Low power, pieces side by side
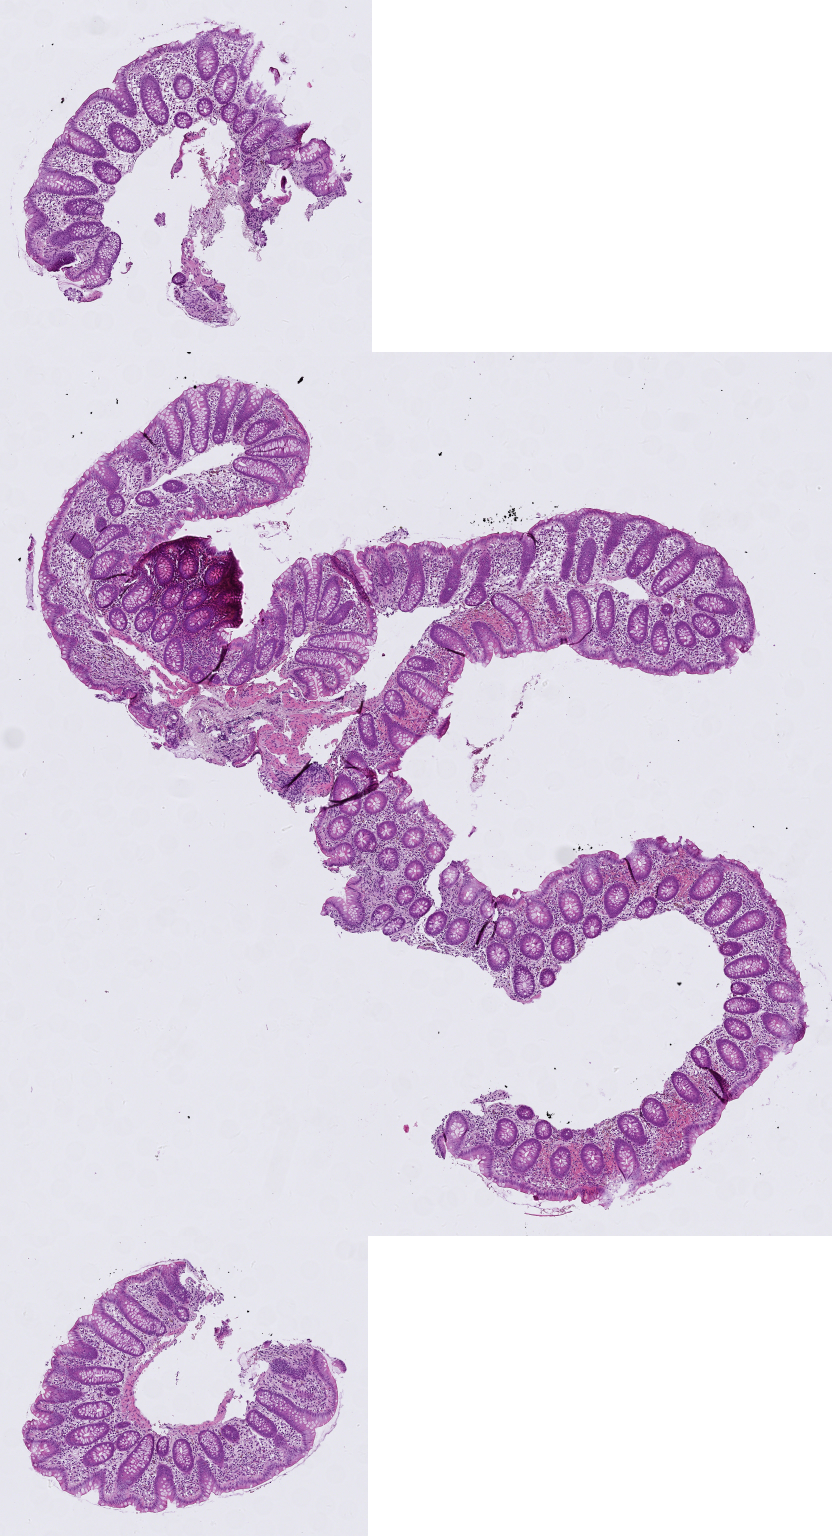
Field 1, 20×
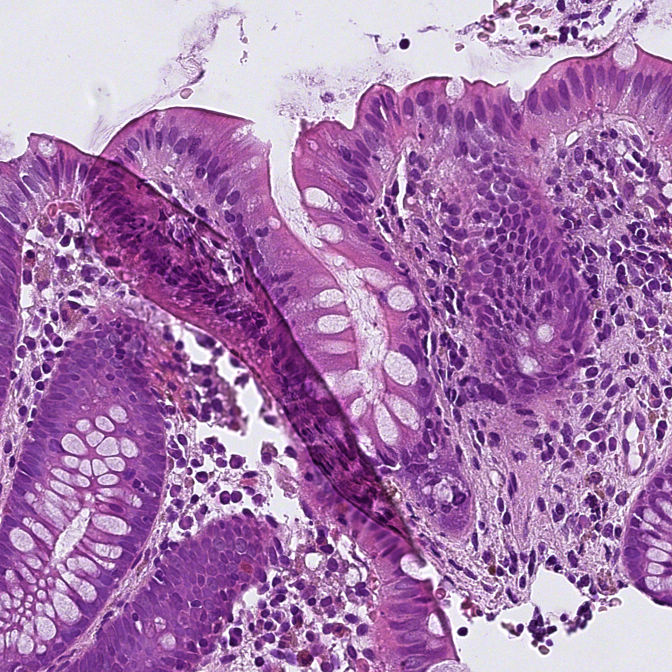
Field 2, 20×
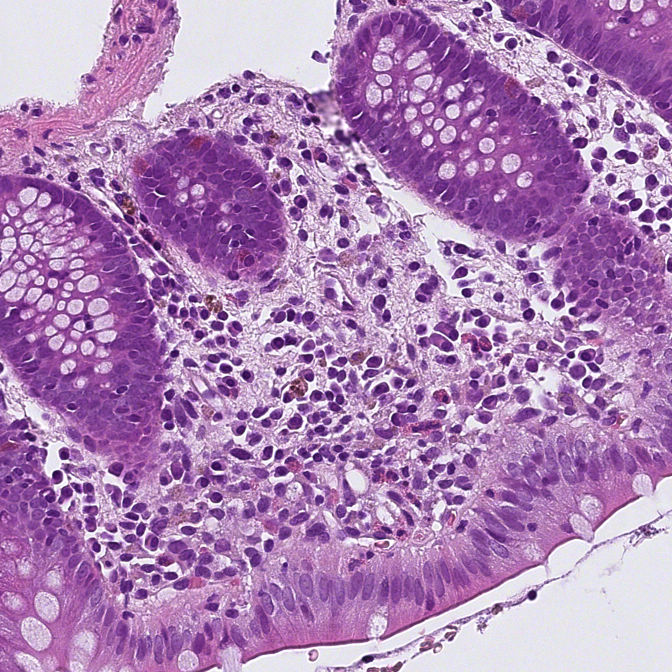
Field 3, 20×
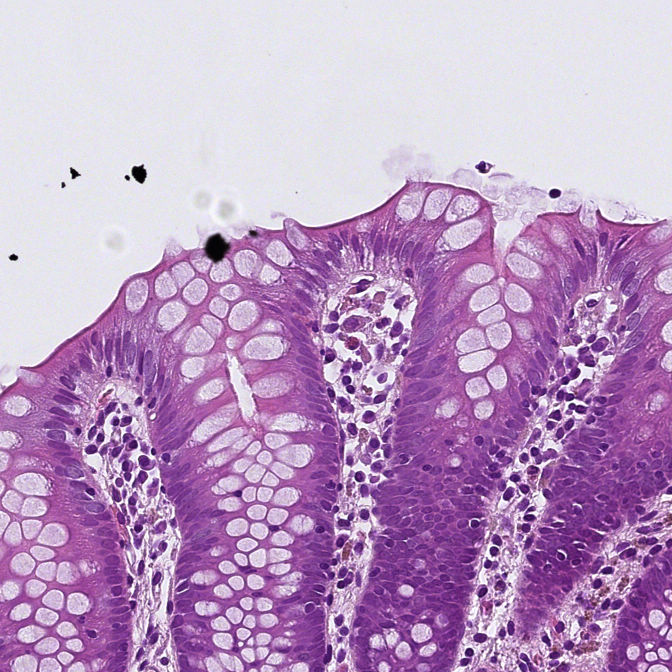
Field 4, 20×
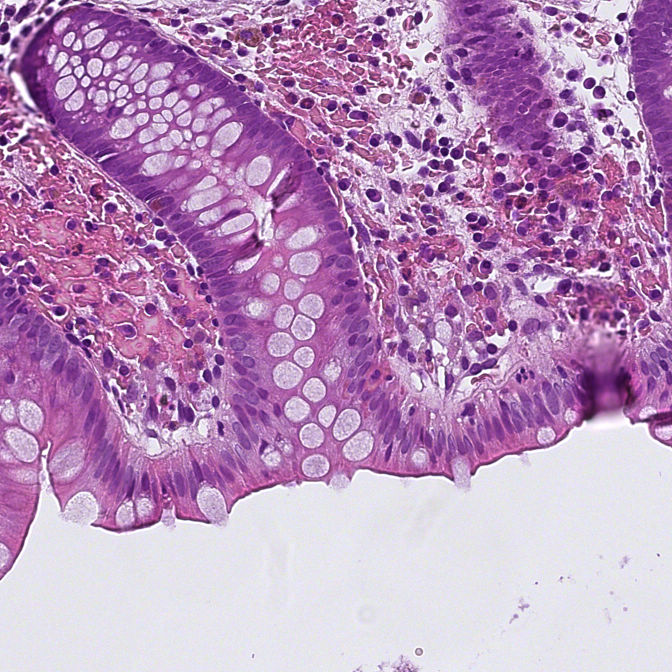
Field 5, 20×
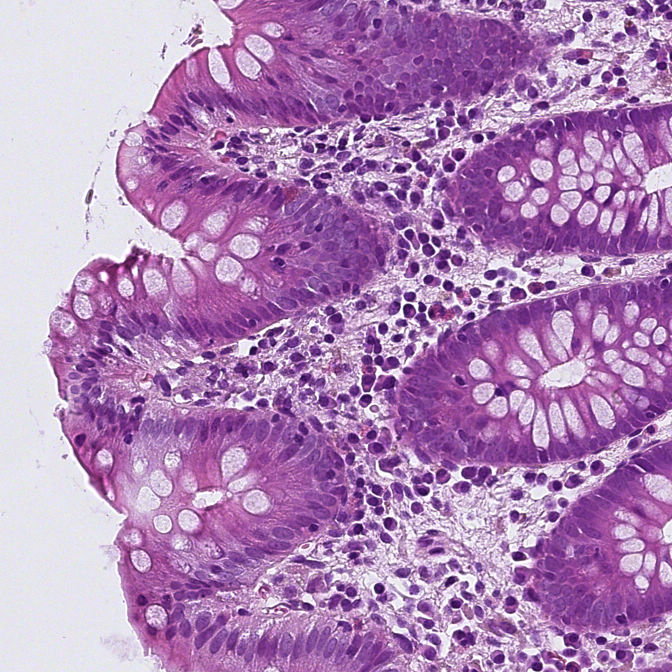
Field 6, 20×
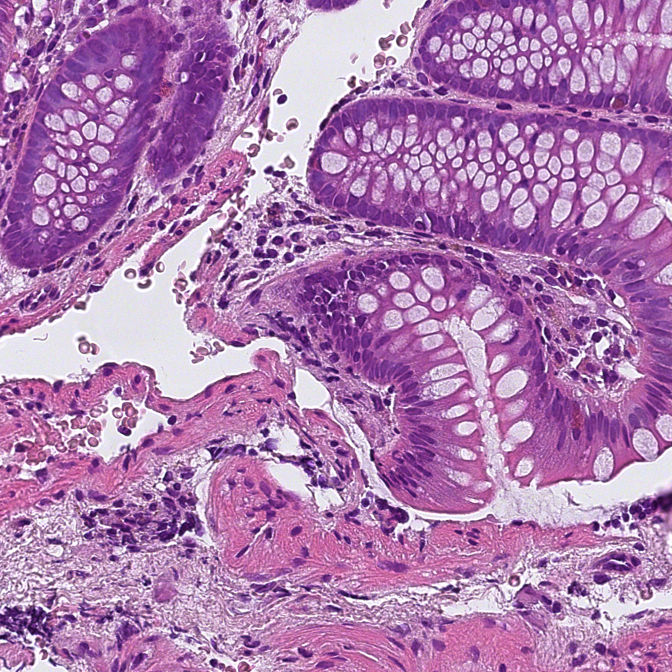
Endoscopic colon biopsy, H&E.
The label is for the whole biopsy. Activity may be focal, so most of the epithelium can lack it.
No active colitis: no neutrophils within the epithelium.